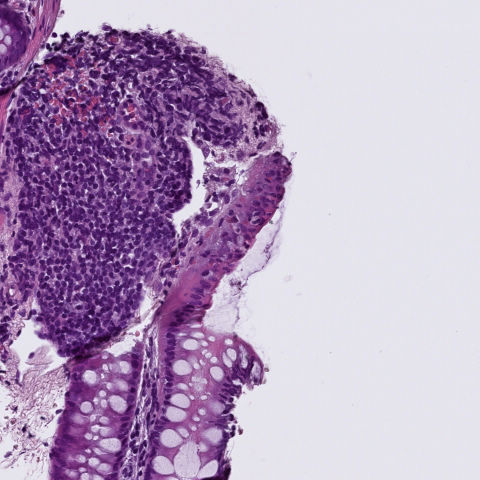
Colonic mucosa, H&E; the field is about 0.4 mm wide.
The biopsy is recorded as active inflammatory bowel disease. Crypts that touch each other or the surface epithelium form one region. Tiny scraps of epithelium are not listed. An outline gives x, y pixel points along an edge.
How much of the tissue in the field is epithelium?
About 30%.
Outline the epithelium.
7,7 0,7 0,72 17,64 31,41 22,17
279,152 253,163 219,226 160,308 160,399 143,479 229,478 227,444 236,399 244,388 260,383 265,369 250,344 208,327 206,317 220,282 237,267 284,198 291,166
141,341 119,354 101,347 65,360 69,389 50,453 50,479 119,478 138,404 145,353